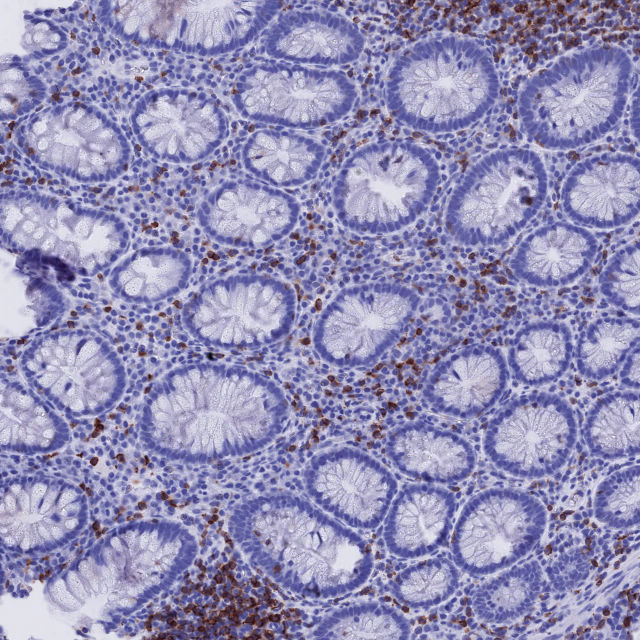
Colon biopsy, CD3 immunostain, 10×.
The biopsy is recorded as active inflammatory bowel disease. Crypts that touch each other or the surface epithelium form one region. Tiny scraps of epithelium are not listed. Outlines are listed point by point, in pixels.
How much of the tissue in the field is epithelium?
About 55%.
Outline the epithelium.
39,11 24,15 20,45 25,53 0,60 0,122 14,120 41,103 47,96 47,88 31,63 55,55 67,46 64,30
16,132 16,141 34,163 81,183 116,179 130,163 130,146 119,127 82,102 53,106
97,13 135,45 216,56 252,41 284,0 229,0 208,11 201,5 212,0 100,0
137,103 131,116 133,129 145,150 156,158 183,163 207,158 225,137 226,117 218,103 203,92 167,88 153,91
341,16 319,11 285,15 272,26 265,40 267,52 279,62 257,64 237,79 232,98 246,118 268,125 256,131 242,150 247,169 266,184 245,179 229,181 201,203 198,221 215,240 235,247 267,247 295,226 297,203 274,186 297,186 310,181 323,161 324,150 310,137 293,130 315,129 340,119 351,109 356,96 355,87 344,75 307,67 342,65 358,58 364,38
483,49 452,36 408,49 388,74 389,109 409,126 430,132 454,131 480,119 499,94 497,72
624,51 608,45 588,49 536,74 519,99 527,134 542,146 569,149 609,132 623,112 632,65
0,191 0,239 26,278 25,295 39,328 66,309 55,279 94,277 111,268 115,293 145,305 169,299 189,284 191,260 180,250 143,248 120,261 129,232 111,213 39,192; excluding 105,227 107,229 107,233 105,236 108,241 108,246 104,250 93,251 84,254 81,250 80,245 74,239 74,237 77,234 80,234 82,239 86,240 93,233 93,229 95,226
428,151 408,142 384,141 354,153 333,189 341,222 369,233 393,232 413,222 431,204 439,181 437,162; excluding 371,183 375,180 390,183 397,188 405,187 407,190 398,204 391,204 383,197 381,193 375,191 371,187
536,154 520,148 498,151 471,167 446,212 446,228 457,241 500,245 526,225 547,193 547,175
592,235 567,223 548,224 519,246 512,267 520,279 535,287 564,287 589,267 597,249
621,154 584,160 572,171 562,190 563,206 570,217 588,226 612,228 639,214 639,160
614,255 600,278 599,286 611,303 628,312 639,314 639,240
111,346 82,329 61,328 36,338 20,361 29,389 0,373 0,450 33,455 63,446 68,429 50,402 72,416 96,415 112,407 123,393 126,374
138,422 152,452 204,464 270,443 287,419 288,403 273,382 255,372 196,362 171,371 150,390
295,296 272,276 236,274 202,287 185,305 183,322 206,345 254,350 289,332 295,319
418,296 393,282 346,288 316,322 314,345 337,366 371,365 408,330 419,308
639,322 626,317 601,317 575,344 563,324 532,323 516,335 507,359 491,347 477,345 443,361 430,376 424,395 442,413 475,417 497,401 506,386 509,366 521,382 541,385 560,377 574,358 578,370 587,378 618,375 633,388 601,398 592,407 584,426 590,449 607,459 638,455
78,487 45,474 1,481 0,545 17,556 36,556 69,543 87,522 87,503
234,509 228,528 253,564 294,593 340,595 359,587 371,571 371,547 297,496 268,494; excluding 355,547 358,551 359,557 353,567 350,570 335,570 333,568 333,565 337,560 338,549 344,545
425,420 401,426 388,437 386,451 395,466 420,481 400,493 380,463 349,448 320,454 304,472 304,488 318,504 358,528 384,522 387,547 404,558 430,554 445,541 455,502 434,484 460,481 475,464 467,441
542,505 512,489 491,489 474,497 464,507 452,536 454,562 437,557 411,566 394,580 392,593 412,609 430,610 455,591 459,582 457,565 474,575 511,565 532,550 543,534 546,513
555,395 522,396 491,421 484,447 499,467 517,476 539,478 564,465 576,439 576,422 567,403
639,466 607,478 596,492 595,514 612,528 627,529 639,525
198,546 193,535 175,522 134,521 53,572 43,594 64,613 78,610 92,597 105,595 98,622 110,633 170,587 191,565
409,626 394,609 365,602 339,609 323,618 313,633 313,639 408,639
540,567 531,563 513,568 483,584 473,601 479,617 489,623 505,623 527,612 544,584
592,544 585,544 561,555 548,569 548,578 555,590 570,591 588,577 594,554